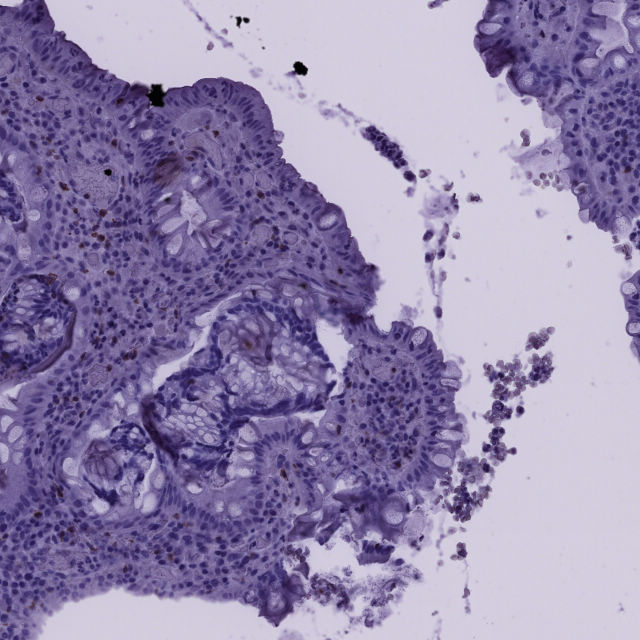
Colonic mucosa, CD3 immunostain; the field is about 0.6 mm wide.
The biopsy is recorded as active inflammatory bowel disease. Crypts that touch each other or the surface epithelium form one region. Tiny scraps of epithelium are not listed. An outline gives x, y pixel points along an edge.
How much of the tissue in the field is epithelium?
About 55%.
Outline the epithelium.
(0, 121) (0, 252) (12, 263) (0, 284) (0, 353) (24, 375) (0, 395) (1, 533) (42, 499) (41, 413) (91, 338) (86, 279) (56, 251) (55, 188) (35, 150)
(0, 4) (0, 38) (99, 107) (135, 153) (149, 242) (167, 271) (212, 269) (251, 227) (235, 191) (177, 148) (179, 122) (203, 106) (227, 112) (342, 266) (340, 279) (295, 262) (247, 270) (185, 309) (178, 331) (153, 336) (56, 455) (74, 514) (112, 535) (172, 516) (244, 536) (265, 506) (267, 457) (286, 446) (299, 537) (322, 545) (348, 523) (358, 538) (403, 538) (468, 440) (456, 405) (462, 370) (409, 319) (377, 325) (376, 270) (343, 211) (283, 157) (262, 95) (204, 78) (156, 105) (57, 30) (44, 0); excluding (322, 323) (340, 328) (350, 344) (371, 339) (395, 347) (416, 367) (423, 388) (421, 441) (391, 484) (373, 484) (343, 446) (353, 384) (336, 379) (318, 339)
(485, 0) (475, 45) (487, 74) (504, 75) (524, 105) (535, 100) (544, 124) (558, 132) (546, 144) (581, 218) (612, 234) (628, 230) (639, 218) (639, 189) (627, 194) (607, 189) (590, 170) (582, 142) (581, 90) (639, 78) (639, 0) (581, 0) (568, 50) (570, 73) (550, 64) (520, 28) (517, 0)
(631, 277) (629, 277) (620, 287) (620, 294) (622, 296) (624, 308) (627, 314) (627, 321) (624, 328) (626, 334) (631, 339) (629, 349) (632, 355) (637, 360) (639, 366) (639, 271)
(18, 639) (40, 639) (47, 619) (62, 610) (67, 602) (78, 603) (87, 598) (106, 594) (111, 589) (120, 588) (134, 596) (155, 595) (160, 600) (178, 601) (181, 598) (194, 597) (206, 602) (224, 602) (236, 598) (242, 603) (255, 606) (270, 621) (279, 622) (292, 611) (303, 591) (303, 582) (297, 574) (288, 573) (283, 567) (276, 566) (244, 588) (210, 593) (189, 581) (158, 583) (146, 581) (141, 577) (136, 565) (125, 564) (111, 573) (91, 575) (82, 581) (68, 584) (55, 600) (49, 602) (37, 616) (29, 620) (21, 630)
(362, 543) (363, 552) (359, 556) (361, 562) (385, 562) (388, 560) (393, 549) (391, 545) (369, 543) (366, 541)